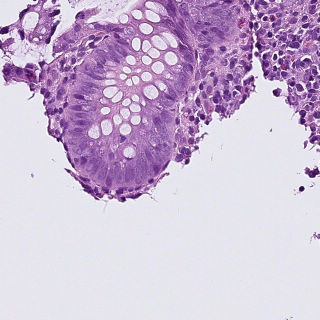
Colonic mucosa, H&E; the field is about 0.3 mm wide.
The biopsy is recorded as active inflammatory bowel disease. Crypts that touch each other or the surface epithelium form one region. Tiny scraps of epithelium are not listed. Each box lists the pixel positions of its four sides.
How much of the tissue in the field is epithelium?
About 50%.
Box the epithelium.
left=0, top=0, right=238, bottom=188
left=2, top=63, right=40, bottom=92